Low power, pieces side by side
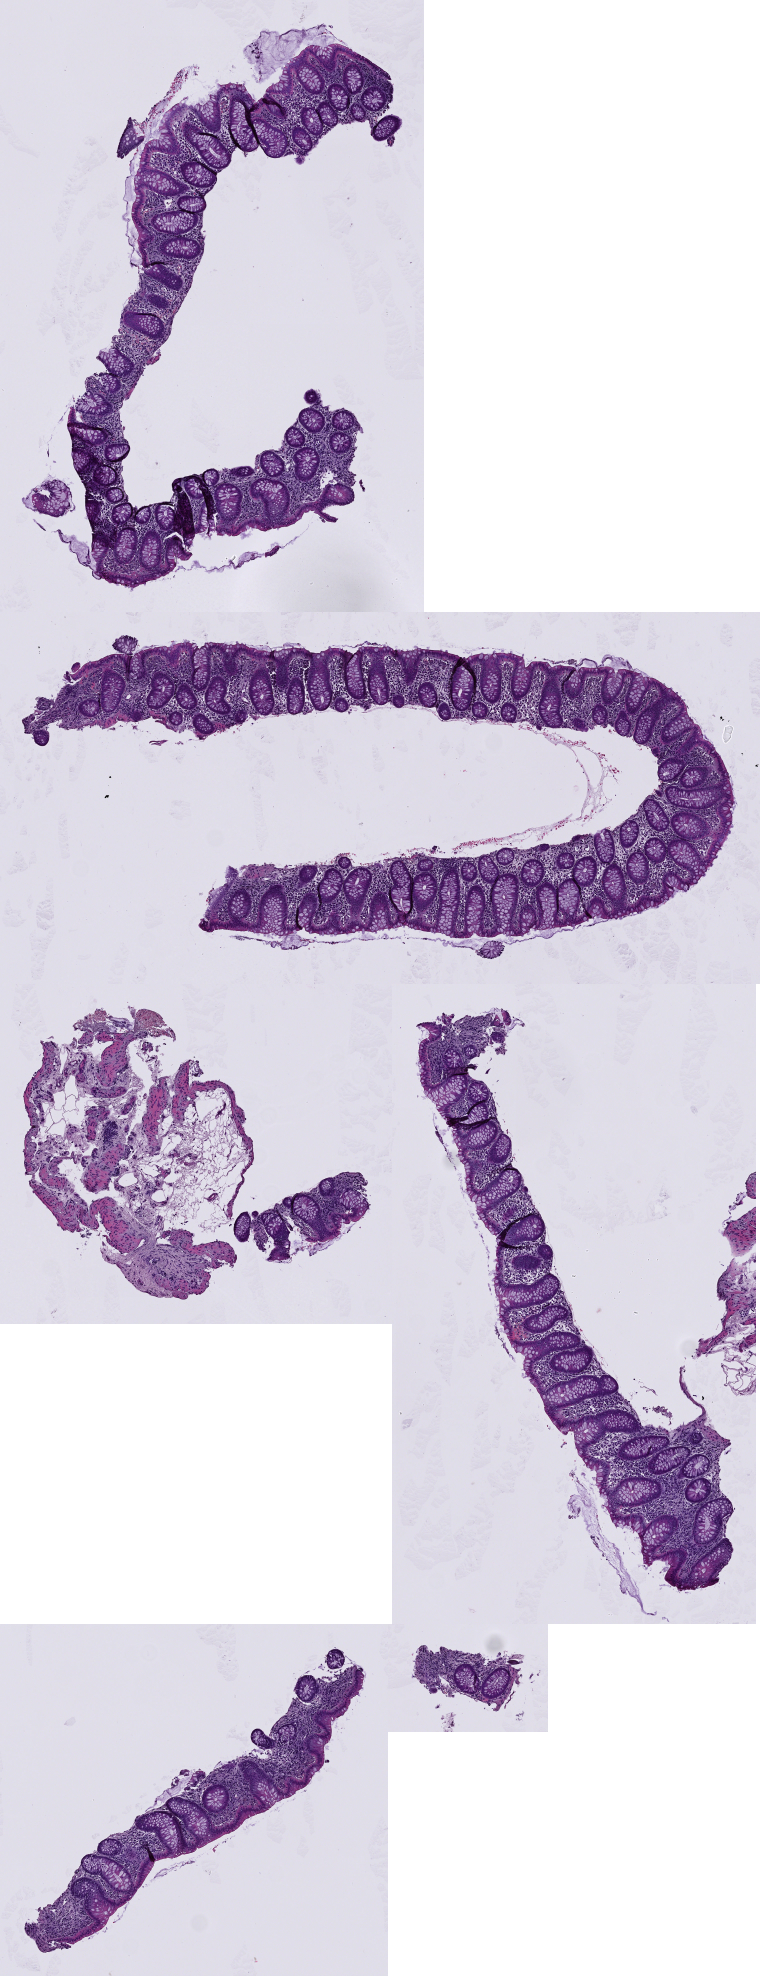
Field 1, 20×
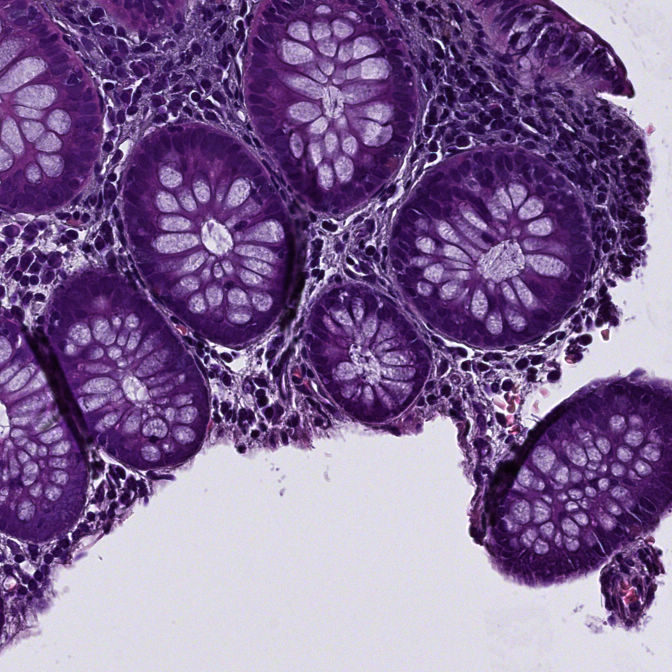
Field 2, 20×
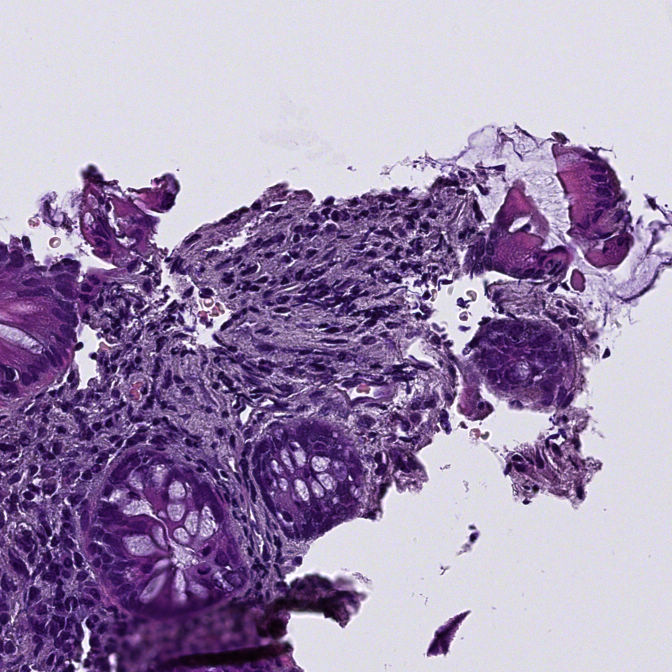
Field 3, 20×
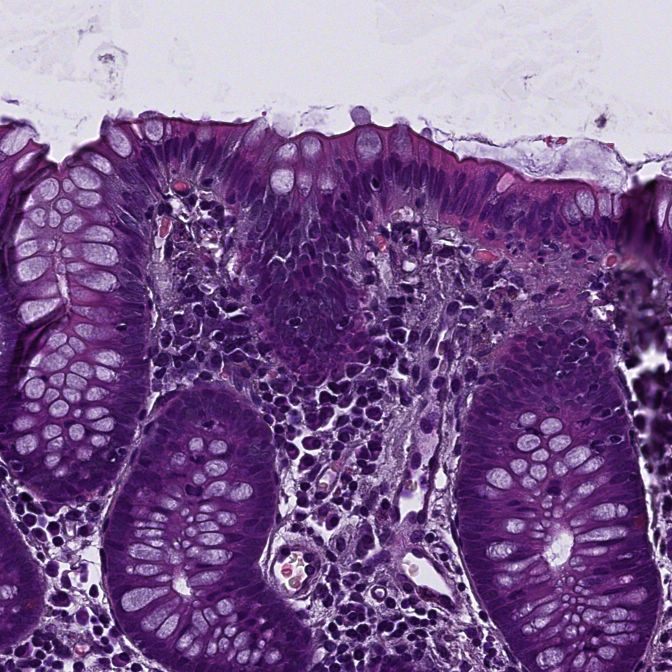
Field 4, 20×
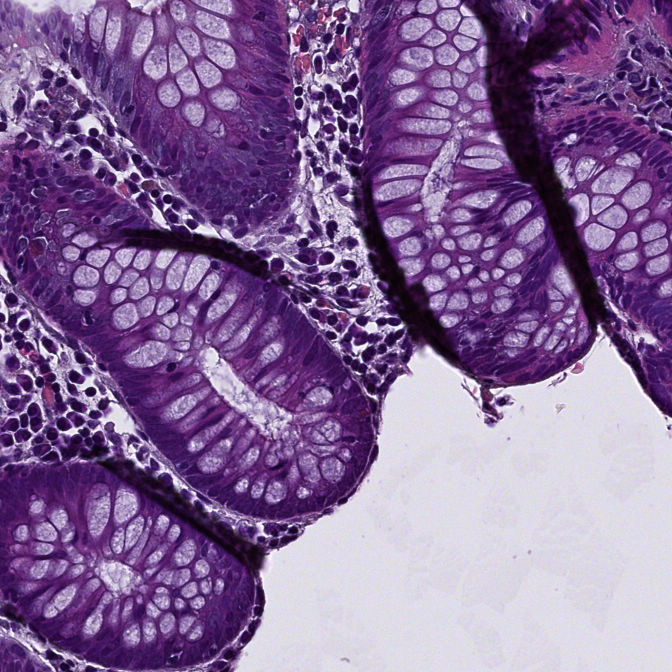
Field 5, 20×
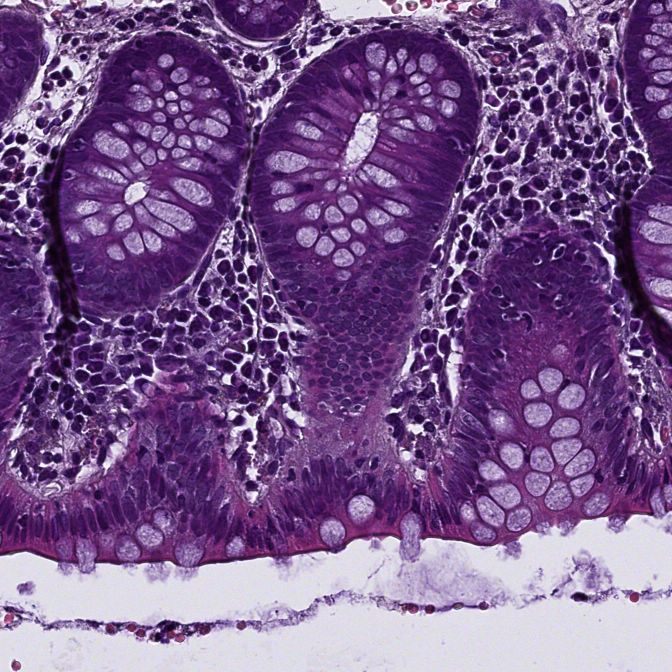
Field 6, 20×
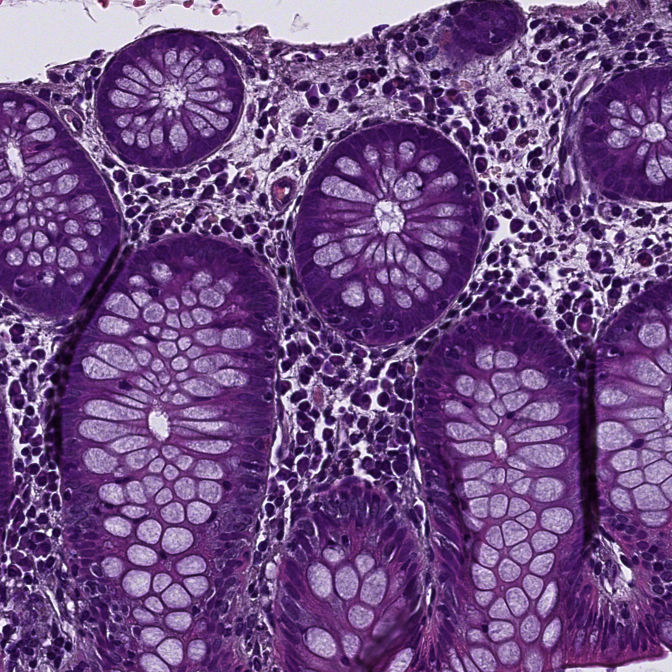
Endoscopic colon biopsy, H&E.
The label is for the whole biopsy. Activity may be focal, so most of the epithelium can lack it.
No active colitis: no neutrophils within the epithelium.